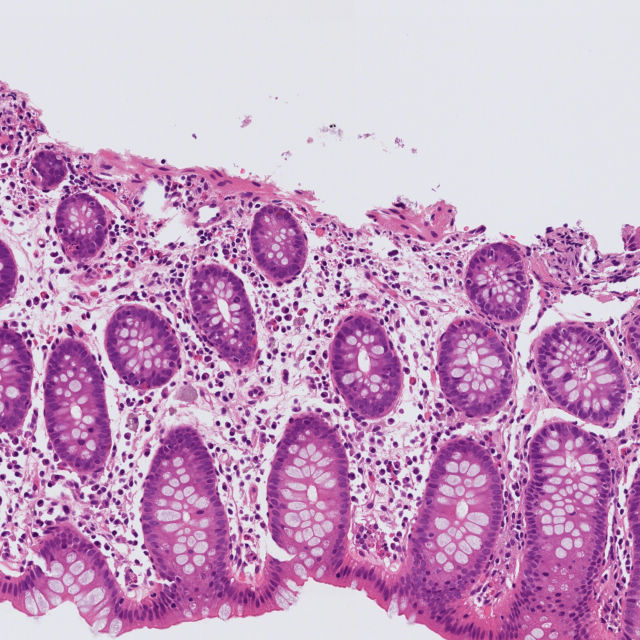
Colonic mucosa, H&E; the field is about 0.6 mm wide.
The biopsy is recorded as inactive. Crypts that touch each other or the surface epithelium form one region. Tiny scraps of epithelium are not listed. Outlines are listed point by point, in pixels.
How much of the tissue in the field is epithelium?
About 45%.
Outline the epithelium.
0,239 0,308 12,296 18,276 13,253
43,150 34,157 30,169 30,178 34,184 47,190 62,182 67,174 67,169 58,154
77,193 64,199 55,214 55,228 67,252 76,260 85,261 102,249 107,239 109,221 105,209 96,198 86,193
268,205 254,216 249,238 257,264 269,278 280,282 301,271 307,258 308,239 288,210
487,244 466,268 466,293 484,314 505,323 515,322 524,316 531,295 526,262 512,243
624,225 621,229 624,249 627,251 639,250 639,226 632,227 627,224
0,327 0,431 7,433 18,428 26,418 32,400 35,366 21,337
68,339 46,366 45,425 60,458 90,473 104,465 113,441 105,381 87,347
121,307 108,323 104,337 112,366 127,384 139,390 163,386 181,363 177,337 152,310 138,305
203,266 193,274 190,284 194,317 210,344 229,365 248,368 258,351 258,332 244,284 221,265
356,314 338,329 330,346 330,372 345,401 376,419 389,413 402,393 402,366 385,330 373,318
461,317 449,326 439,341 437,370 440,386 448,400 467,417 492,415 507,402 517,380 513,362 503,342 486,325 473,317
545,330 534,356 551,400 586,422 601,426 613,421 624,405 627,381 612,347 579,323 561,322
639,313 628,322 626,329 627,345 639,364
0,570 0,604 38,617 44,604 68,601 89,625 117,636 277,612 311,579 363,591 445,639 639,639 639,470 628,502 632,569 614,634 599,622 597,593 616,477 599,441 564,421 546,424 530,445 523,559 512,591 492,609 479,611 470,599 504,521 502,480 488,452 463,437 440,450 408,553 392,570 351,551 350,464 335,429 313,414 286,429 267,484 271,537 290,558 269,554 248,581 232,569 218,474 189,425 163,439 143,484 140,522 158,580 143,597 130,597 100,550 67,523 47,526 31,547 43,566 30,561 16,576